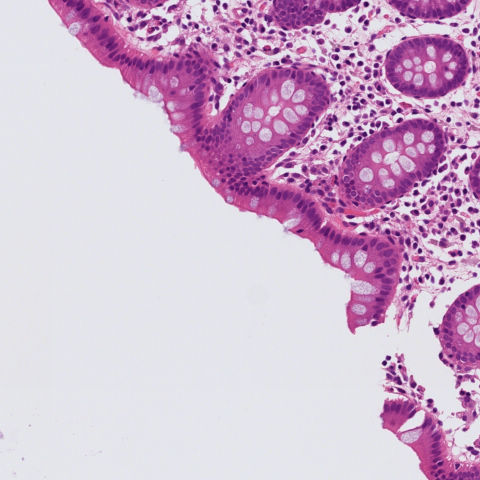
Colon biopsy, H&E, 10×.
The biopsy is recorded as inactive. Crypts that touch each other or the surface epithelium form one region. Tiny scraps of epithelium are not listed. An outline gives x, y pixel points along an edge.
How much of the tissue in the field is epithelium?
About 50%.
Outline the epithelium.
48,0 100,63 111,63 133,89 162,105 182,149 226,203 278,221 365,288 350,293 350,329 384,321 401,277 397,248 380,237 352,232 292,186 266,180 267,171 328,108 331,92 321,76 296,67 268,69 214,113 212,86 219,66 199,44 184,52 147,51 92,0
271,14 277,25 293,30 314,26 329,14 345,12 361,0 275,0
437,123 412,119 377,132 357,146 339,172 339,194 357,212 378,208 407,195 432,175 447,148 446,135
413,37 399,44 386,59 386,76 398,91 417,99 435,99 463,84 470,61 458,43 439,35
388,1 394,8 405,16 413,19 431,21 447,19 464,11 472,0
479,284 454,301 440,328 445,353 463,366 479,366
384,404 380,415 383,424 416,453 427,479 479,479 479,462 457,460 449,450 441,424 420,405 408,399